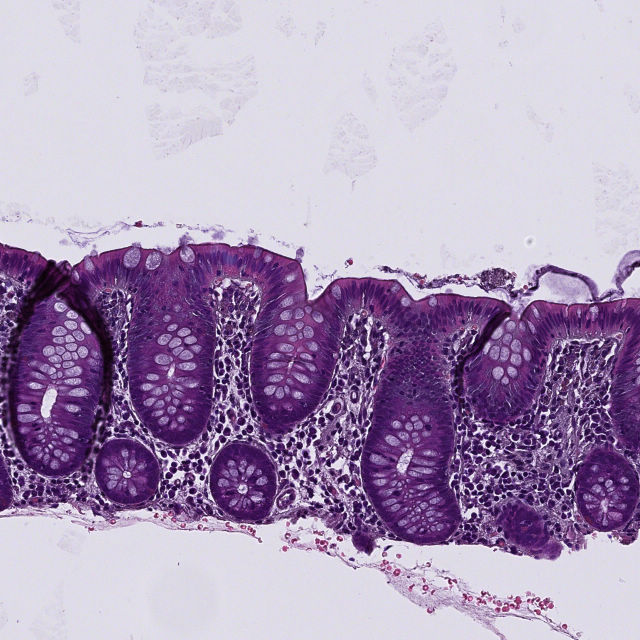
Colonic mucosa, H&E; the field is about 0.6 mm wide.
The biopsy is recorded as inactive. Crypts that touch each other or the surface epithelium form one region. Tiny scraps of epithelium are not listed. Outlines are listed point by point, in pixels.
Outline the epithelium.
(0, 242) (0, 273) (32, 284) (8, 374) (10, 433) (28, 466) (48, 477) (67, 476) (85, 463) (94, 410) (111, 374) (112, 341) (94, 296) (108, 289) (131, 295) (131, 401) (154, 436) (181, 446) (199, 436) (212, 409) (218, 342) (212, 293) (224, 279) (251, 281) (261, 291) (251, 383) (262, 423) (276, 435) (324, 398) (346, 320) (367, 312) (382, 323) (389, 353) (361, 474) (378, 514) (402, 541) (442, 544) (462, 518) (450, 487) (456, 434) (441, 342) (456, 331) (476, 335) (465, 358) (468, 391) (477, 413) (498, 424) (532, 404) (557, 342) (617, 335) (610, 415) (619, 439) (639, 450) (639, 298) (609, 290) (606, 301) (538, 300) (516, 308) (453, 293) (416, 299) (396, 280) (338, 279) (311, 298) (298, 261) (255, 245) (185, 242) (166, 251) (134, 244) (72, 265)
(0, 453) (0, 512) (10, 506) (13, 498) (13, 491) (11, 486) (11, 477) (8, 468)
(113, 440) (98, 453) (96, 482) (111, 501) (130, 508) (140, 507) (157, 490) (161, 474) (158, 462) (140, 443) (131, 439)
(233, 443) (222, 450) (211, 468) (210, 491) (227, 515) (239, 522) (253, 523) (263, 519) (273, 506) (277, 489) (276, 470) (260, 449) (245, 443)
(502, 508) (497, 523) (508, 538) (536, 556) (553, 557) (560, 553) (560, 545) (548, 532) (536, 512) (513, 502)
(596, 449) (581, 465) (575, 481) (576, 503) (592, 527) (611, 532) (631, 518) (639, 498) (639, 480) (625, 458) (611, 449)
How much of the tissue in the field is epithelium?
About 55%.